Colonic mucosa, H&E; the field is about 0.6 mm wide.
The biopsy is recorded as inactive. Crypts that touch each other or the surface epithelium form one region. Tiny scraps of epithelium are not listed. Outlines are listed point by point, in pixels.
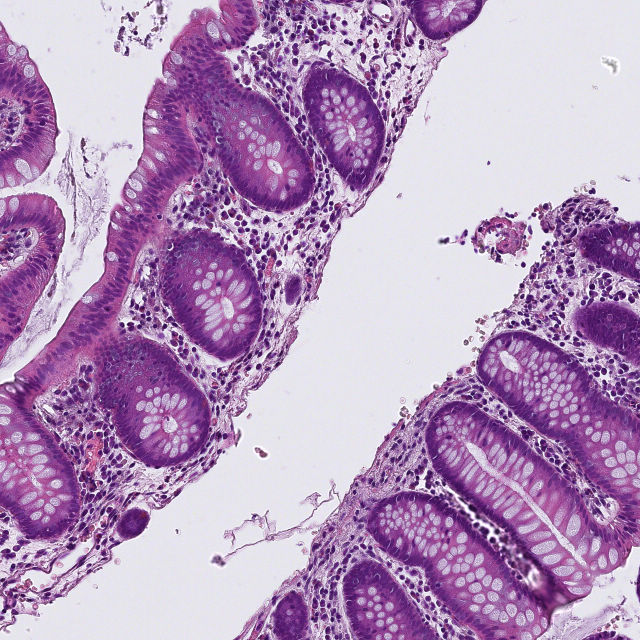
Epithelium makes up about 50% of the tissue, in 12 regions, 9 cut by the border.
Epithelium:
0,21 0,96 16,100 25,111 20,135 12,146 0,151 0,190 39,176 56,153 59,134 49,87 27,48 17,44
254,0 220,0 217,12 191,12 147,100 142,154 111,212 100,279 56,336 0,385 0,505 32,539 58,539 82,508 73,465 37,415 39,398 82,361 94,367 96,401 112,416 123,443 147,466 188,461 209,439 208,402 170,352 116,330 140,252 158,238 172,196 201,166 189,121 211,142 237,191 256,206 281,214 302,206 313,192 313,163 284,116 266,97 240,84 231,70 228,53 245,46 259,25
315,68 303,88 309,126 343,182 363,190 383,152 384,121 365,87 333,68
402,0 421,32 435,41 449,39 470,26 478,18 485,2
45,194 24,192 0,197 0,232 31,229 37,236 26,259 0,281 0,368 55,275 65,243 66,223 57,202
170,234 159,248 160,289 178,322 222,361 248,351 262,325 264,297 244,253 209,231
578,239 585,259 639,281 639,222 598,225 588,229
509,330 481,350 479,377 521,420 571,452 617,504 615,517 598,522 519,436 476,406 452,401 425,433 433,466 537,570 536,584 521,581 469,520 435,495 386,497 366,524 386,554 424,572 434,595 479,639 540,639 557,610 587,597 639,547 639,419 606,398 574,356
574,315 575,326 587,339 615,351 639,367 639,317 616,303 597,303 581,308
145,512 136,508 129,511 119,522 117,530 124,539 129,540 140,535 147,527 149,520
290,592 279,602 273,614 275,636 277,639 311,639 308,607 299,593
346,576 345,612 358,639 441,639 382,565 362,561